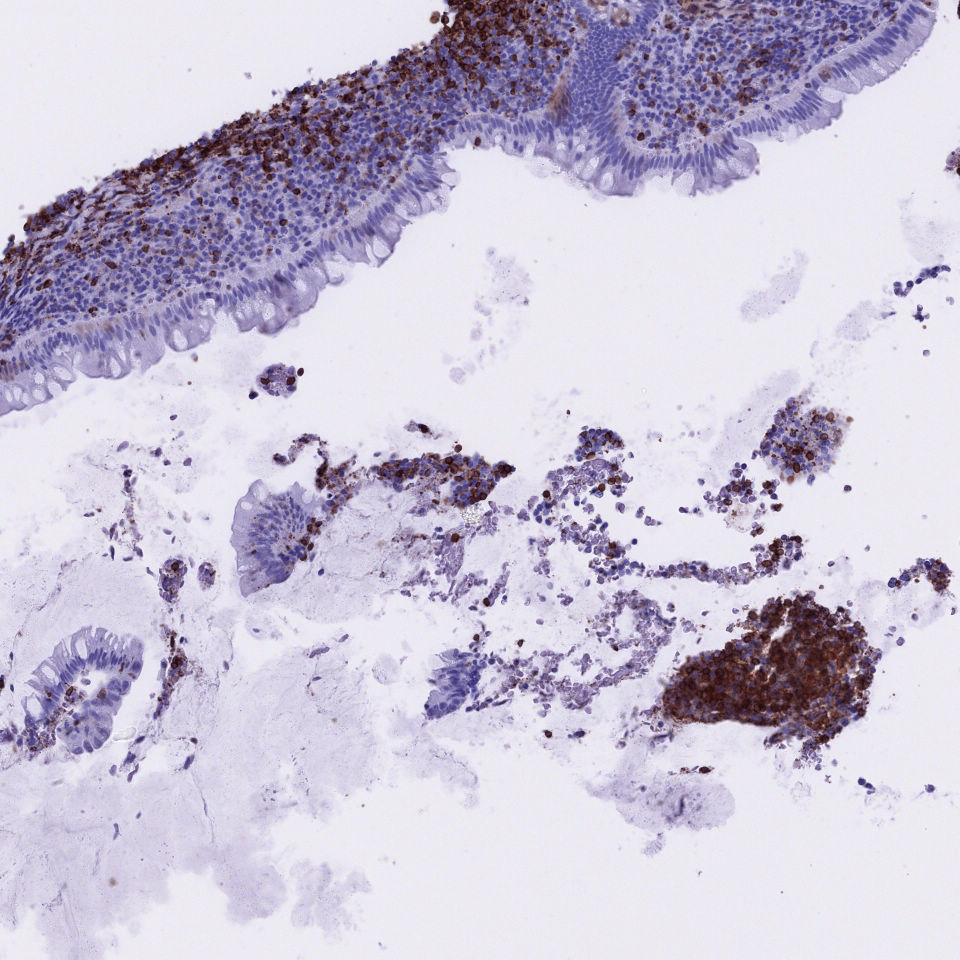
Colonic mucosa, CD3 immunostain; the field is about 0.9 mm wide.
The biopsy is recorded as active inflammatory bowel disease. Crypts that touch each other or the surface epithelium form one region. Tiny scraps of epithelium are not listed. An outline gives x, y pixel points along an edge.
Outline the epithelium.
(939, 0) (908, 0) (876, 34) (823, 65) (790, 95) (706, 141) (672, 153) (645, 151) (632, 144) (620, 103) (625, 59) (645, 39) (659, 15) (661, 0) (566, 0) (574, 11) (581, 38) (574, 58) (561, 74) (555, 99) (545, 111) (516, 119) (475, 115) (430, 129) (418, 143) (406, 173) (375, 205) (360, 207) (347, 224) (326, 231) (274, 271) (224, 289) (196, 290) (148, 310) (117, 313) (97, 322) (33, 336) (0, 359) (0, 415) (47, 403) (53, 398) (49, 385) (54, 382) (65, 390) (76, 378) (75, 368) (89, 378) (120, 379) (134, 369) (137, 360) (144, 367) (157, 363) (166, 347) (175, 352) (195, 348) (209, 339) (220, 312) (245, 332) (255, 329) (266, 336) (278, 334) (327, 286) (344, 281) (342, 275) (329, 274) (328, 262) (342, 256) (352, 264) (369, 264) (368, 247) (378, 264) (388, 260) (408, 224) (397, 213) (397, 207) (404, 205) (409, 216) (430, 212) (433, 206) (427, 194) (437, 194) (443, 176) (453, 171) (446, 161) (446, 147) (464, 149) (470, 144) (474, 149) (488, 150) (498, 146) (509, 155) (523, 156) (532, 145) (535, 157) (548, 159) (607, 196) (630, 196) (646, 180) (669, 173) (674, 180) (686, 173) (693, 177) (691, 196) (726, 188) (743, 180) (746, 171) (754, 170) (759, 160) (751, 142) (754, 137) (778, 137) (791, 127) (801, 136) (827, 127) (841, 116) (843, 102) (827, 100) (825, 89) (831, 89) (834, 95) (857, 95) (893, 75) (930, 37) (937, 22)
(297, 484) (279, 494) (269, 492) (260, 500) (257, 481) (235, 508) (231, 544) (236, 551) (239, 587) (245, 596) (285, 583) (289, 571) (279, 560) (279, 554) (289, 551) (306, 536) (320, 536) (331, 519) (328, 505) (316, 496) (306, 502) (306, 492)
(140, 640) (134, 638) (127, 644) (124, 637) (104, 628) (85, 628) (71, 635) (69, 645) (61, 641) (53, 654) (32, 672) (34, 678) (28, 681) (41, 694) (42, 711) (38, 718) (28, 714) (25, 725) (36, 730) (50, 721) (62, 696) (78, 676) (91, 671) (111, 674) (112, 679) (82, 703) (80, 710) (56, 731) (58, 738) (75, 756) (100, 749) (109, 739) (113, 717) (123, 698) (142, 672) (144, 646)
(466, 651) (453, 648) (439, 655) (444, 665) (433, 672) (429, 682) (434, 688) (424, 705) (426, 715) (433, 720) (453, 714) (468, 695) (465, 672) (470, 662)
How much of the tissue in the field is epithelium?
About 15%.